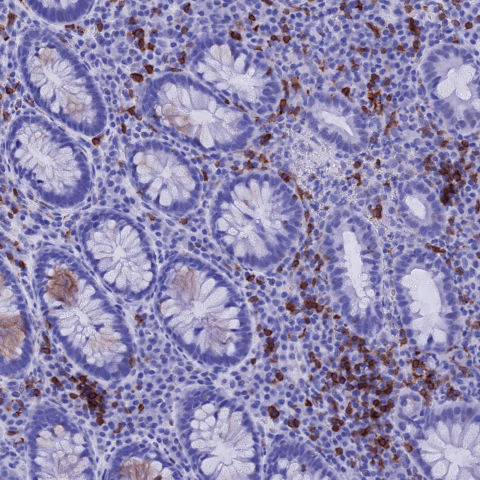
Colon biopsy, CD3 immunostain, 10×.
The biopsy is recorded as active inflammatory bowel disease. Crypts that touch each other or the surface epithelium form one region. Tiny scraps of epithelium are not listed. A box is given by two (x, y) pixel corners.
Epithelium:
(5, 115)-(92, 208)
(18, 30)-(107, 136)
(26, 0)-(94, 23)
(142, 34)-(281, 152)
(302, 92)-(371, 153)
(422, 45)-(479, 130)
(34, 248)-(136, 380)
(79, 210)-(253, 366)
(127, 140)-(201, 215)
(210, 173)-(303, 270)
(321, 209)-(386, 335)
(391, 249)-(461, 353)
(397, 182)-(445, 236)
(0, 258)-(34, 377)
(27, 406)-(97, 479)
(105, 443)-(184, 479)
(177, 387)-(339, 479)
(397, 394)-(479, 479)
Epithelium makes up about 45% of the tissue, in 18 regions, 7 cut by the border.